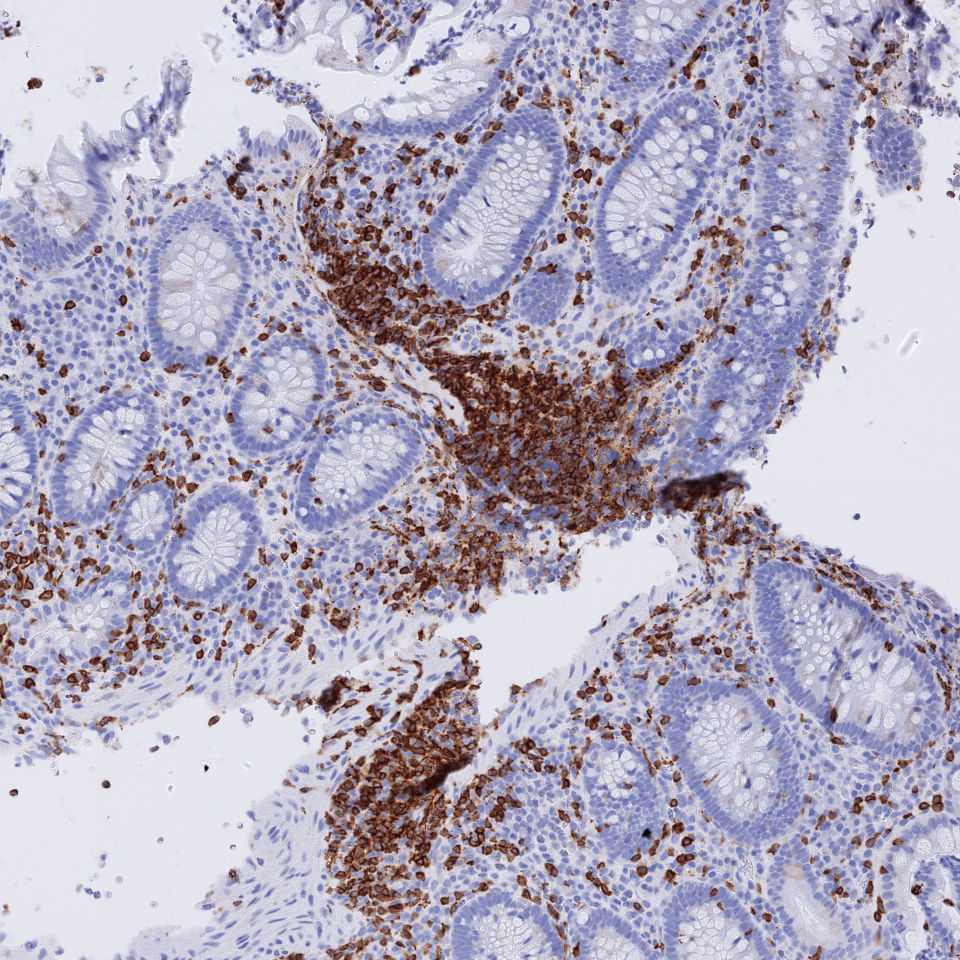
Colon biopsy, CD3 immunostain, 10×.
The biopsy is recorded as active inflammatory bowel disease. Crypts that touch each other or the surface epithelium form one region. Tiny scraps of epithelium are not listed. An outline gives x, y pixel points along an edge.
Epithelium:
(188, 69) (170, 64) (155, 104) (145, 103) (148, 95) (121, 115) (121, 128) (107, 138) (85, 132) (81, 159) (59, 136) (46, 174) (28, 168) (29, 182) (14, 186) (19, 195) (0, 199) (1, 231) (24, 268) (44, 275) (65, 271) (99, 242) (114, 209) (112, 170) (139, 157) (141, 140) (155, 131) (167, 111) (182, 112) (191, 93)
(331, 142) (319, 137) (309, 124) (291, 114) (283, 121) (285, 130) (279, 136) (263, 130) (252, 138) (250, 128) (242, 126) (238, 129) (237, 146) (244, 158) (251, 162) (275, 165) (300, 159) (319, 168) (330, 162)
(247, 32) (251, 38) (258, 39) (264, 30) (273, 29) (275, 37) (271, 50) (278, 55) (289, 53) (299, 44) (304, 45) (311, 34) (325, 34) (334, 42) (317, 48) (314, 60) (319, 66) (378, 75) (379, 68) (374, 60) (394, 44) (398, 54) (392, 66) (395, 69) (402, 63) (417, 31) (427, 26) (427, 16) (435, 5) (443, 3) (452, 8) (449, 13) (436, 16) (434, 20) (454, 17) (475, 0) (429, 0) (417, 22) (389, 35) (378, 25) (373, 13) (358, 0) (312, 0) (310, 4) (318, 7) (312, 31) (307, 30) (301, 20) (300, 8) (305, 0) (291, 0) (279, 16) (274, 13) (271, 4) (265, 2) (257, 7); excluding (360, 15) (363, 18) (364, 26) (361, 31) (355, 34) (358, 54) (354, 61) (348, 58) (348, 54) (343, 48) (340, 27) (344, 21) (353, 15)
(547, 0) (507, 0) (482, 32) (480, 42) (491, 50) (486, 58) (459, 58) (431, 78) (440, 82) (439, 86) (422, 94) (410, 91) (397, 99) (389, 95) (371, 107) (356, 104) (339, 113) (333, 125) (358, 140) (426, 141) (452, 136) (492, 105) (535, 33); excluding (383, 110) (397, 102) (399, 103) (416, 102) (419, 104) (423, 102) (428, 102) (431, 112) (429, 114) (420, 113) (416, 116) (408, 116) (403, 121) (387, 117) (384, 114)
(547, 108) (527, 107) (485, 135) (425, 228) (425, 274) (445, 296) (471, 304) (499, 292) (555, 208) (564, 137)
(691, 93) (659, 107) (606, 174) (594, 248) (604, 288) (621, 300) (656, 277) (685, 233) (720, 154) (721, 115)
(614, 99) (640, 99) (668, 79) (726, 0) (617, 0) (604, 63)
(919, 0) (763, 5) (767, 128) (752, 261) (735, 289) (701, 400) (676, 423) (675, 453) (690, 472) (722, 475) (775, 420) (811, 321) (831, 292) (860, 85) (885, 34) (926, 29) (930, 16); excluding (795, 0) (800, 0) (806, 4) (803, 9) (813, 15) (811, 17) (812, 21) (817, 22) (814, 29) (816, 31) (823, 30) (826, 36) (834, 41) (833, 44) (828, 43) (821, 47) (824, 54) (828, 57) (822, 57) (818, 63) (808, 57) (803, 51) (798, 52) (793, 49) (790, 41) (784, 34) (784, 29) (789, 17) (795, 21) (799, 20) (794, 10) (789, 7) (789, 5)
(885, 110) (877, 128) (869, 133) (869, 164) (886, 193) (917, 189) (922, 182) (923, 145) (916, 142) (914, 131) (905, 121)
(209, 199) (194, 199) (165, 218) (145, 252) (145, 323) (154, 355) (170, 374) (217, 362) (236, 337) (252, 289) (253, 268) (236, 224); excluding (204, 253) (214, 261) (215, 269) (222, 268) (223, 270) (219, 274) (205, 279) (205, 294) (208, 298) (193, 299) (190, 303) (189, 314) (178, 316) (177, 312) (181, 306) (175, 303) (173, 298) (176, 295) (195, 295) (197, 277) (191, 274) (187, 279) (175, 279) (173, 277) (173, 267) (183, 254) (190, 253) (192, 259) (195, 260) (199, 253)
(560, 255) (549, 256) (517, 289) (516, 312) (531, 326) (554, 327) (571, 300) (575, 278) (569, 263)
(304, 336) (275, 339) (245, 363) (227, 415) (239, 450) (251, 456) (281, 451) (314, 419) (327, 394) (328, 364)
(702, 318) (692, 309) (682, 309) (641, 326) (627, 341) (623, 351) (627, 363) (636, 369) (659, 367) (673, 361) (702, 333)
(1, 386) (0, 442) (11, 435) (13, 440) (8, 447) (19, 447) (21, 459) (17, 461) (8, 457) (0, 460) (0, 529) (24, 508) (32, 489) (39, 482) (37, 437) (29, 411) (19, 394)
(147, 393) (117, 391) (77, 424) (50, 478) (55, 513) (62, 522) (90, 526) (105, 519) (152, 455) (159, 407)
(158, 481) (148, 481) (138, 486) (119, 513) (115, 537) (130, 552) (153, 550) (169, 536) (174, 527) (177, 499) (167, 486)
(239, 489) (220, 485) (186, 512) (166, 555) (167, 582) (179, 596) (213, 600) (252, 562) (262, 520) (257, 502)
(408, 421) (393, 413) (363, 411) (322, 436) (296, 492) (295, 516) (306, 530) (322, 532) (348, 523) (397, 488) (422, 454) (420, 436)
(133, 573) (114, 569) (35, 606) (22, 626) (32, 664) (71, 667) (102, 659) (133, 620) (138, 598)
(760, 565) (752, 578) (754, 625) (794, 704) (880, 759) (907, 761) (932, 748) (943, 732) (944, 698) (916, 645) (813, 568) (787, 559)
(605, 736) (585, 748) (583, 789) (596, 837) (607, 855) (632, 861) (657, 848) (666, 828) (665, 809) (647, 754) (630, 742)
(673, 678) (657, 695) (655, 715) (705, 816) (749, 849) (787, 835) (808, 810) (810, 793) (779, 713) (742, 681)
(959, 761) (945, 774) (942, 810) (904, 829) (886, 849) (872, 917) (857, 917) (823, 886) (802, 839) (774, 849) (766, 894) (793, 948) (808, 959) (910, 959) (906, 934) (915, 931) (922, 914) (931, 939) (959, 955) (959, 922) (947, 909) (959, 916)
(449, 943) (451, 959) (514, 959) (516, 954) (518, 959) (660, 959) (631, 922) (605, 906) (579, 909) (568, 941) (542, 906) (502, 889) (480, 895) (456, 914)
(663, 904) (663, 941) (667, 959) (692, 959) (690, 947) (702, 941) (708, 930) (703, 924) (705, 916) (710, 922) (716, 919) (723, 921) (719, 932) (722, 939) (730, 931) (737, 933) (731, 942) (732, 948) (736, 949) (740, 944) (745, 947) (735, 956) (736, 959) (777, 959) (744, 906) (721, 887) (687, 883) (676, 889)
Epithelium makes up about 35% of the tissue, in 25 regions, 9 cut by the border.